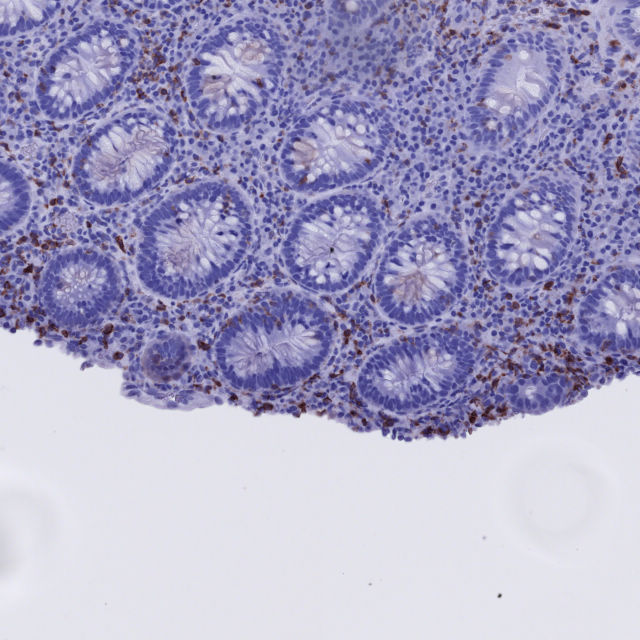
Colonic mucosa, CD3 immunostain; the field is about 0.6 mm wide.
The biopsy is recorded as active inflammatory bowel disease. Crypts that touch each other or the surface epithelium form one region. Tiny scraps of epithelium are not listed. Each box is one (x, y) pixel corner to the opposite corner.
Epithelium:
(0, 0) to (65, 37)
(36, 21) to (136, 120)
(73, 109) to (176, 205)
(187, 19) to (288, 131)
(281, 99) to (395, 193)
(328, 0) to (393, 32)
(466, 26) to (566, 150)
(608, 0) to (639, 55)
(623, 113) to (639, 173)
(0, 160) to (33, 236)
(41, 249) to (122, 328)
(137, 180) to (253, 299)
(283, 193) to (383, 292)
(375, 215) to (468, 325)
(487, 172) to (578, 287)
(141, 334) to (195, 382)
(215, 290) to (334, 393)
(357, 324) to (482, 412)
(503, 373) to (572, 416)
(578, 266) to (639, 354)
Epithelium makes up about 40% of the tissue, in 20 regions, 6 cut by the border.